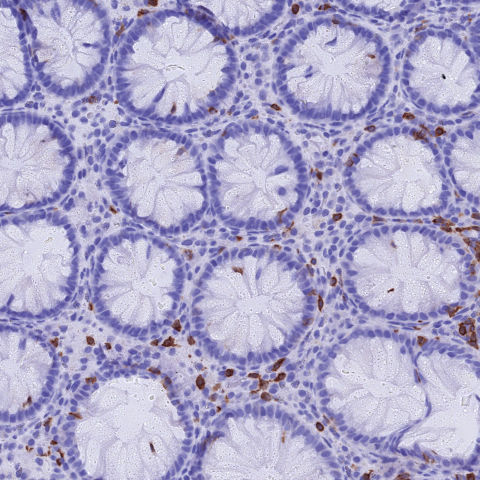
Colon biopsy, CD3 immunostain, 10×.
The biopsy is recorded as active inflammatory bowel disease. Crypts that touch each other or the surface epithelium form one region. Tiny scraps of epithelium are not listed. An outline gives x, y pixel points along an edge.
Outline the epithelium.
0,113 0,149 4,151 11,138 25,147 32,158 42,159 46,164 38,185 19,185 13,181 6,190 0,191 0,235 12,240 7,232 11,226 26,239 36,228 60,230 69,254 67,258 60,255 54,280 44,276 35,284 27,276 10,289 5,289 0,279 0,263 0,315 9,319 54,319 68,307 76,289 81,245 68,217 47,207 65,195 74,181 75,149 62,129 44,116 25,111
0,0 0,18 8,23 6,36 12,50 0,66 0,107 24,100 35,80 52,95 72,98 101,78 112,35 110,14 102,2
308,166 290,137 254,120 226,127 206,156 187,136 150,127 125,131 104,157 105,184 115,203 137,222 171,235 209,215 245,231 290,224 308,194; excluding 257,154 260,157 260,160 255,165 255,168 263,172 263,180 261,181 254,177 244,182 234,180 232,176 239,172 239,163 244,157 251,157 254,154; excluding 148,149 158,149 170,156 170,164 175,169 175,180 167,179 154,192 140,192 140,183 133,177 133,173 144,159 141,153
287,0 240,0 232,11 228,0 176,0 174,8 140,17 116,59 117,100 132,114 158,123 189,125 208,118 227,100 237,79 232,39 271,26; excluding 140,45 148,42 156,46 166,36 167,27 183,29 184,36 190,43 179,48 178,53 181,56 207,53 211,60 222,63 218,66 218,77 209,88 193,90 182,75 168,79 162,71 139,61 137,54
308,22 287,40 275,60 278,93 292,113 304,120 361,119 379,104 390,83 387,46 369,28 343,18; excluding 311,44 315,42 320,49 325,51 333,50 336,57 352,52 359,54 360,57 357,63 357,82 359,86 357,88 352,87 341,78 323,72 323,64 311,49
335,0 350,11 384,21 402,21 418,11 423,0
479,119 450,132 440,144 407,125 377,132 347,160 346,189 360,207 380,216 438,215 454,192 479,209; excluding 385,149 418,146 422,154 422,165 430,175 433,190 423,192 412,206 406,207 404,197 409,195 406,192 391,193 391,174 380,173 374,167 375,160
479,18 466,39 449,29 429,28 409,43 401,84 412,103 438,115 456,115 479,105
122,230 96,246 91,304 96,319 115,333 145,341 176,318 185,263 165,241; excluding 141,253 143,255 143,267 140,272 142,279 146,278 152,264 155,262 162,267 162,276 168,275 170,281 165,285 158,286 159,301 156,300 154,292 151,294 141,292 138,295 137,304 131,309 124,303 124,298 133,291 133,285 128,280 118,278 115,274 115,269 117,266 130,264 135,256
291,253 234,247 205,264 190,293 191,335 208,357 261,366 296,347 316,318 318,299 310,269; excluding 228,273 239,277 248,289 260,297 270,296 275,292 284,296 279,311 261,317 262,332 255,339 247,336 241,339 224,332 224,323 233,318 237,303 235,299 230,299 229,305 224,306 226,298 223,293 223,280
350,243 341,264 343,283 358,308 372,319 449,319 477,289 478,268 458,238 442,230 384,224 365,230; excluding 364,252 373,252 379,247 395,252 401,243 417,243 422,251 432,255 441,267 435,277 436,286 427,283 424,295 416,303 410,303 405,298 402,286 389,286 377,282 378,277 389,272 383,266 364,261
0,323 0,366 14,351 19,369 31,375 18,391 8,381 0,387 0,422 18,423 33,418 52,398 59,358 54,344 42,334
61,426 61,446 81,478 120,479 112,456 120,439 112,422 111,412 116,407 102,406 101,400 112,381 136,377 157,382 163,394 156,398 153,410 166,421 170,436 151,439 148,447 154,462 142,463 134,475 125,479 173,479 191,453 194,454 191,479 219,479 223,456 217,453 217,447 234,448 235,430 247,437 252,430 269,439 275,434 279,453 308,463 310,479 344,479 337,459 319,435 296,415 275,404 253,402 225,411 194,449 194,424 183,383 174,368 163,364 104,362 75,389; excluding 95,418 97,422 103,423 104,425 101,429 98,430 99,433 95,438 96,448 98,450 98,457 96,459 95,465 94,466 91,464 90,467 88,468 87,467 87,451 89,442 93,438 90,433 87,431 84,432 81,431 82,428 80,426 80,424
320,355 320,408 353,444 459,470 479,463 479,358 470,349 359,327; excluding 467,374 477,381 477,384 469,389 467,396 477,408 477,435 472,445 464,452 437,448 434,444 441,438 445,429 423,424 440,411 436,397 441,389 456,394 469,385; excluding 371,348 389,352 399,369 395,384 400,392 385,401 378,416 364,415 356,400 351,398 354,387 346,390 340,387 344,382 341,367 346,366 355,355
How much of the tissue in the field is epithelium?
About 60%.